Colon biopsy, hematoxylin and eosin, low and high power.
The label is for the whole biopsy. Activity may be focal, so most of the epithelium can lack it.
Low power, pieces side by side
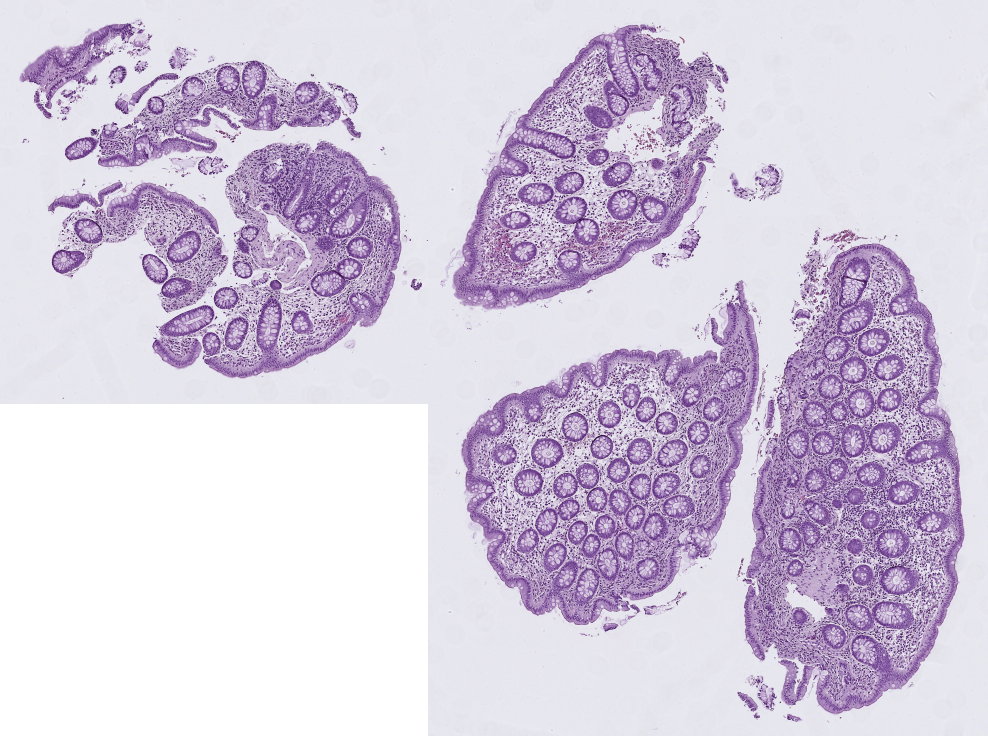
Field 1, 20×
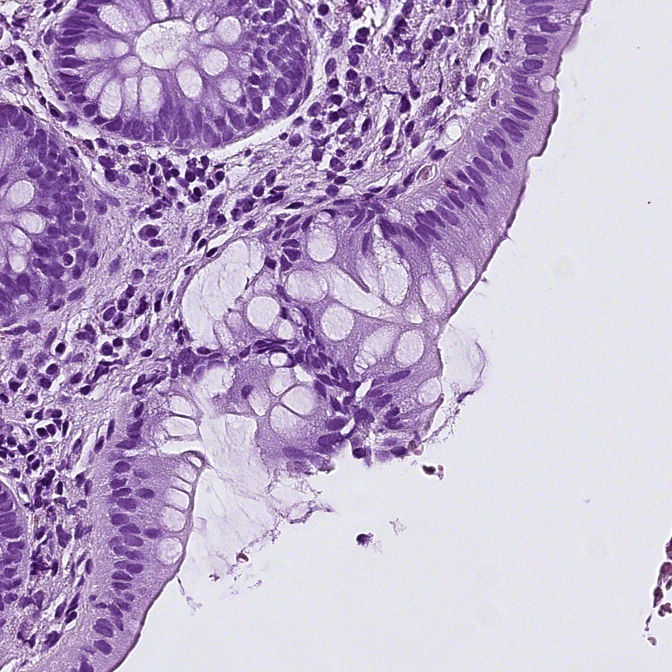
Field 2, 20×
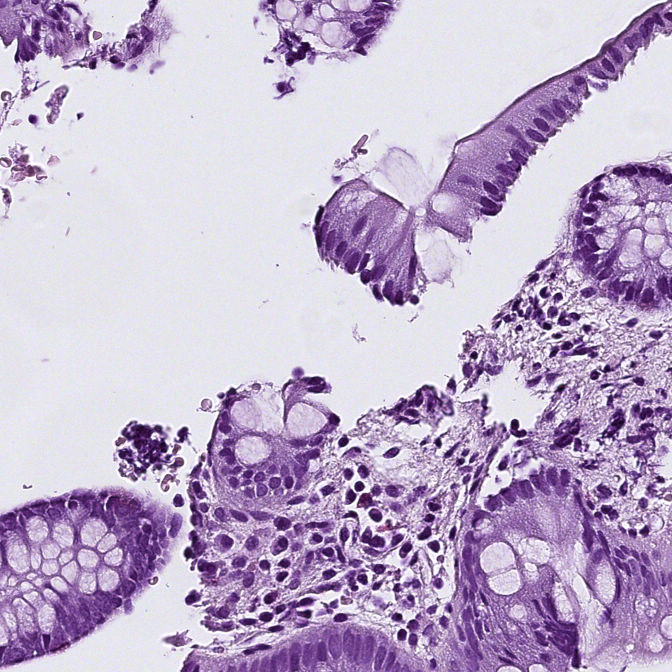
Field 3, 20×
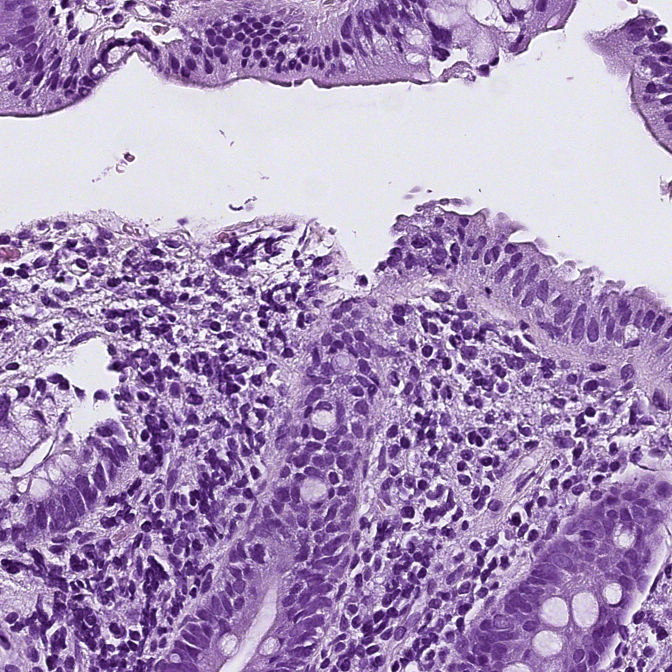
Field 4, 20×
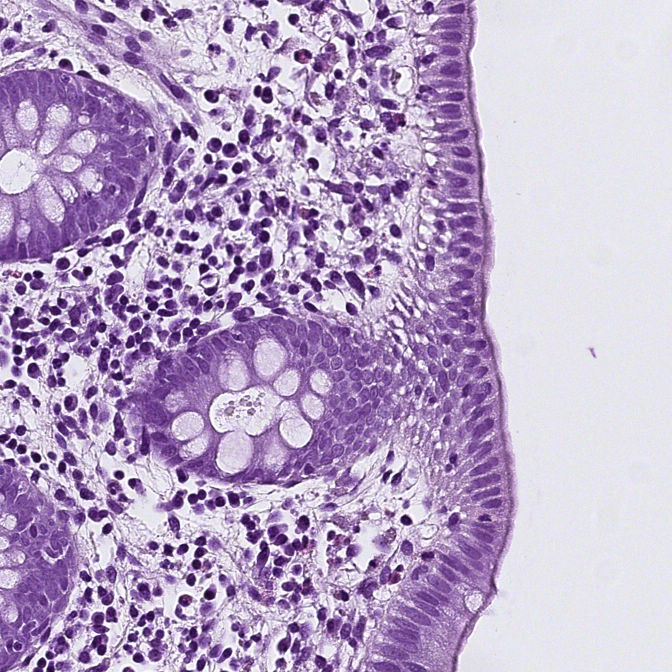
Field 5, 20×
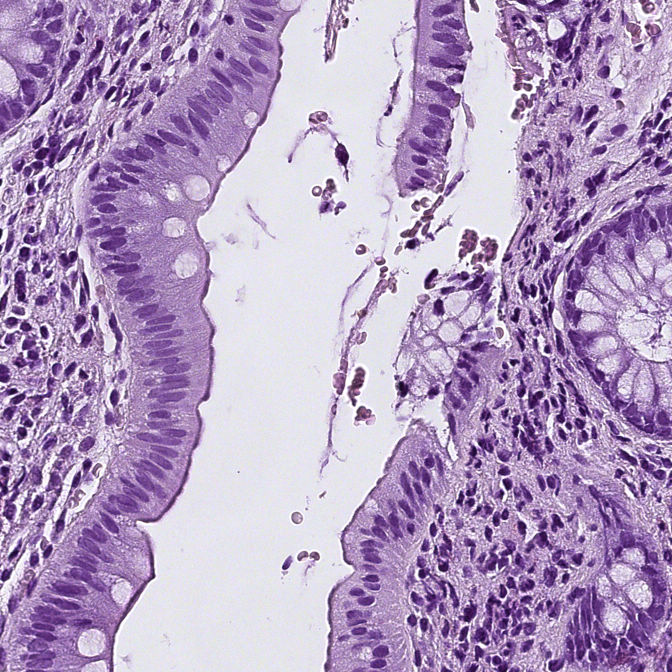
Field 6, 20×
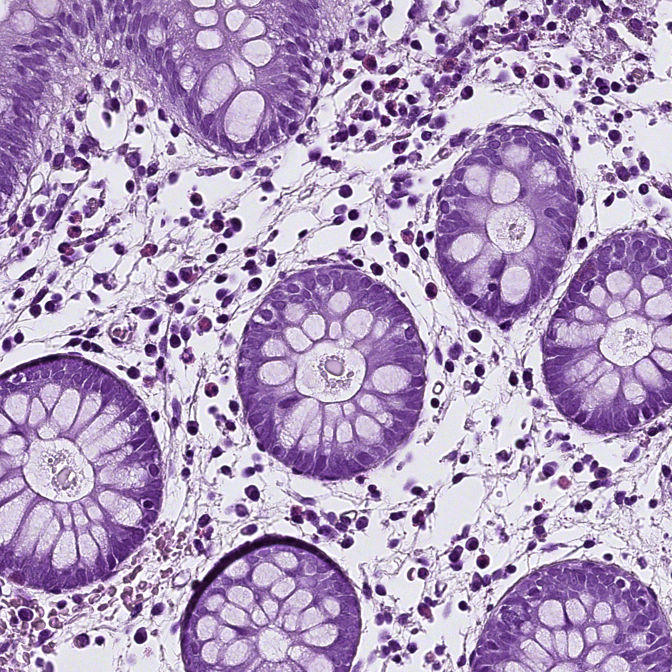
Colonic mucosa without active inflammation.